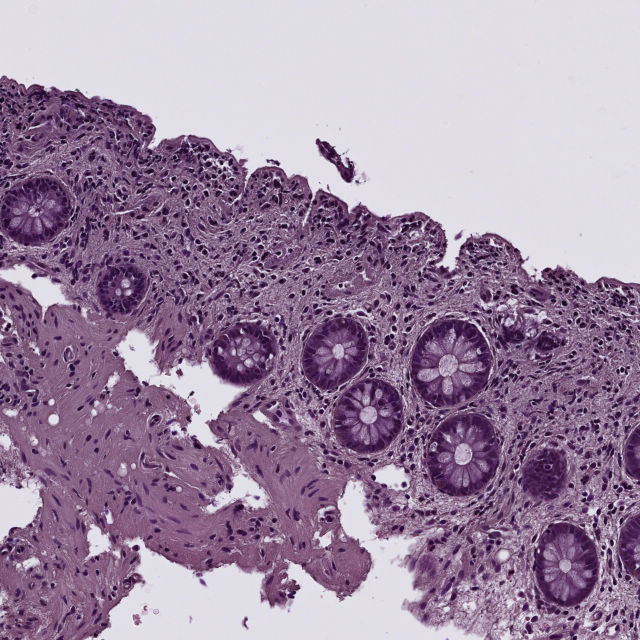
Colonic mucosa, H&E; the field is about 0.6 mm wide.
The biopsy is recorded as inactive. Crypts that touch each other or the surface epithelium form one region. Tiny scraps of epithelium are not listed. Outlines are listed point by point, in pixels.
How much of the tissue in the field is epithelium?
About 15%.
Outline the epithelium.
(52, 177) (33, 177) (16, 184) (0, 207) (3, 231) (20, 244) (48, 243) (68, 222) (71, 197) (66, 187)
(120, 263) (109, 267) (99, 278) (95, 296) (107, 314) (127, 316) (140, 306) (149, 282) (139, 266)
(258, 322) (238, 323) (215, 341) (210, 363) (226, 382) (248, 387) (262, 381) (274, 369) (278, 354) (276, 339)
(353, 319) (338, 317) (314, 331) (303, 349) (301, 362) (306, 376) (325, 391) (352, 378) (366, 360) (369, 341) (362, 326)
(380, 379) (366, 379) (349, 388) (333, 413) (332, 426) (339, 442) (362, 455) (386, 449) (404, 426) (405, 409) (400, 395)
(466, 321) (446, 319) (433, 324) (413, 350) (412, 382) (422, 399) (437, 407) (470, 400) (488, 382) (494, 361) (487, 341)
(500, 316) (502, 334) (511, 343) (527, 344) (545, 354) (562, 346) (559, 337) (530, 315) (514, 310) (506, 311)
(478, 414) (449, 418) (434, 432) (425, 449) (433, 483) (456, 499) (477, 494) (495, 476) (501, 460) (497, 433) (493, 425)
(542, 448) (527, 460) (522, 469) (521, 485) (526, 495) (538, 502) (547, 503) (557, 499) (565, 490) (569, 465) (559, 451)
(639, 426) (624, 447) (624, 459) (627, 471) (639, 483)
(552, 525) (539, 539) (533, 570) (543, 596) (549, 602) (569, 608) (580, 604) (593, 592) (600, 575) (600, 560) (594, 542) (583, 530) (570, 523)
(639, 512) (632, 517) (622, 529) (617, 546) (617, 551) (623, 560) (626, 570) (638, 579)